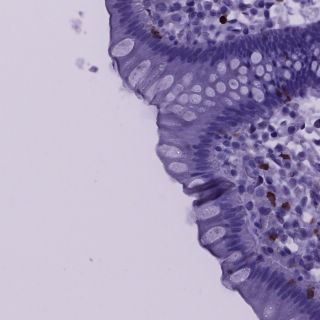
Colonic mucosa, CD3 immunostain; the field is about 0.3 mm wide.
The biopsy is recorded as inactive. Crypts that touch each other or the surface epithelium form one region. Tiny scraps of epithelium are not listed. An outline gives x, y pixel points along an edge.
Epithelium:
104,0 110,56 126,88 154,108 156,153 192,198 197,238 220,263 224,283 259,319 319,319 314,284 258,252 238,191 216,158 237,128 319,90 319,21 177,46 149,22 141,0
Epithelium makes up about 60% of the tissue, in 1 region, 1 cut by the border.